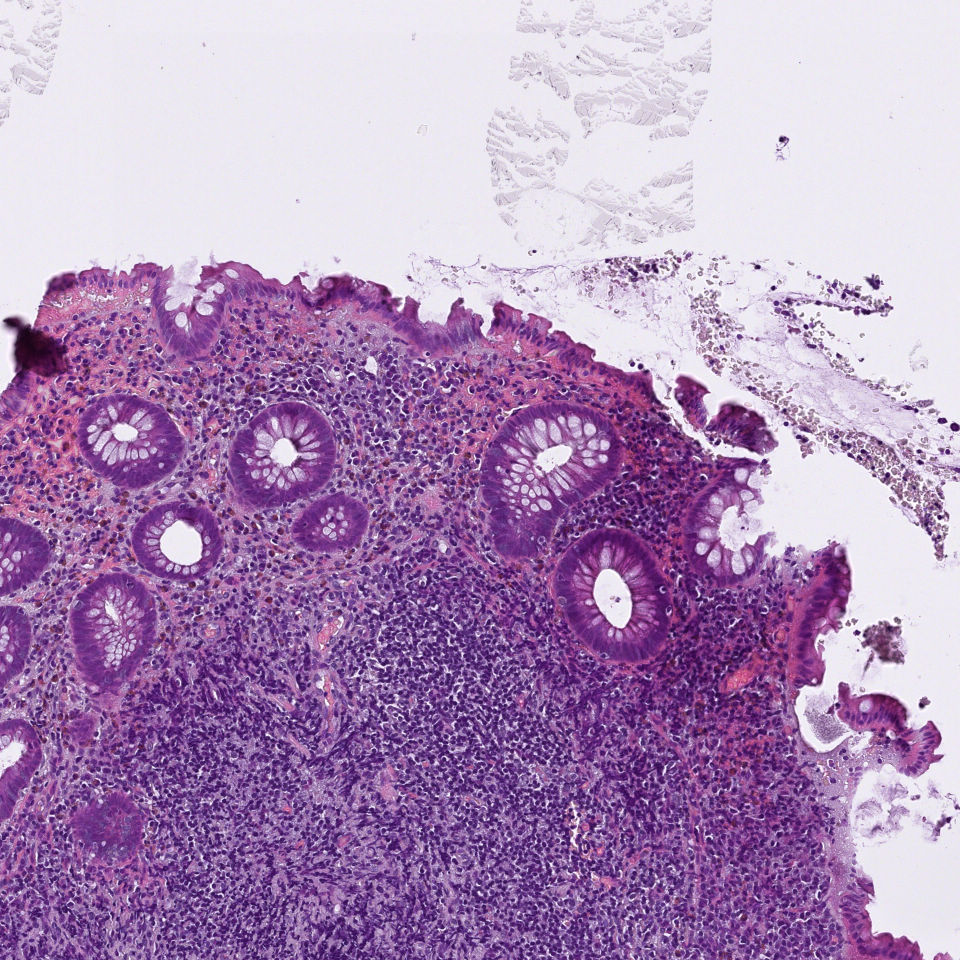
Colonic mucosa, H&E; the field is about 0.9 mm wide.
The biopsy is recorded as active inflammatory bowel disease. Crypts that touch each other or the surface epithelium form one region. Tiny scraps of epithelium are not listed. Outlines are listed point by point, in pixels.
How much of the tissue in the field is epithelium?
About 20%.
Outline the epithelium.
34,373 17,371 7,388 0,393 0,428 16,419 32,400 39,382
41,300 45,305 53,306 84,295 139,295 151,302 153,320 162,342 184,359 195,358 211,345 226,314 234,306 272,304 307,313 351,313 362,320 384,324 426,352 446,356 475,348 521,348 588,380 615,388 645,407 658,403 649,378 595,360 594,350 576,342 564,331 553,329 552,322 532,313 525,315 521,310 499,302 492,309 493,317 484,334 481,328 485,320 481,314 454,304 443,323 423,321 414,300 408,298 403,302 381,284 347,275 323,278 315,287 309,288 298,278 282,283 265,278 249,265 227,261 203,270 188,304 181,302 169,308 174,299 170,293 175,283 172,270 154,263 140,263 128,273 96,266 53,279
678,379 673,397 687,421 696,430 724,436 735,447 760,456 773,448 774,438 764,419 756,412 733,402 726,402 708,419 709,412 703,399 708,390 691,378
113,393 77,421 76,444 100,476 137,490 171,474 186,446 164,409 135,395
172,501 157,506 138,522 132,534 132,548 148,571 162,579 187,584 204,578 217,564 225,540 207,509; excluding 177,521 193,528 200,536 201,557 189,565 172,561 161,549 163,534
320,413 300,403 274,405 239,433 230,450 239,505 249,511 271,509 325,485 338,454 334,434; excluding 280,439 287,439 298,454 296,459 288,466 279,464 271,457 271,451 275,443
366,509 343,493 327,496 298,518 292,536 300,546 316,553 344,551 358,544 367,530
597,411 569,402 536,403 511,417 488,446 480,486 488,533 500,555 514,561 540,555 561,516 615,477 623,445; excluding 569,446 572,449 572,453 568,460 561,465 557,465 551,471 546,472 536,464 538,454 546,449 559,445
746,456 728,461 691,507 682,526 683,553 699,579 721,588 745,583 757,573 766,557 768,539 765,535 736,551 728,548 719,535 722,518 729,507 736,506 738,512 743,513 761,496 751,484 759,462
9,605 0,606 0,693 23,671 33,640 27,615
0,516 0,597 37,581 50,564 53,555 49,543 39,530 13,517
127,573 94,580 78,595 70,617 79,675 104,696 116,695 133,676 157,634 148,588
595,531 559,564 557,605 590,650 616,662 642,662 657,654 669,633 670,588 637,538; excluding 605,569 614,571 621,578 630,594 630,616 623,627 614,625 599,608 594,596 596,580
836,543 819,554 800,604 790,646 789,690 793,694 804,686 816,687 822,682 826,669 817,637 840,624 847,611 852,572 845,552
23,719 9,719 0,723 0,753 12,742 23,745 18,759 0,778 0,824 11,816 22,791 44,757 39,734
91,715 82,715 73,722 70,726 70,732 73,736 80,740 84,740 92,736 96,730 97,722 95,718
840,688 838,700 833,706 844,723 859,732 873,732 884,739 906,741 909,744 909,753 897,769 898,772 916,778 940,760 942,756 936,754 935,750 941,744 942,737 934,723 928,722 919,728 909,725 908,710 892,696 880,693 855,694 846,686
112,793 80,812 73,820 72,827 77,844 85,854 104,864 121,864 137,850 144,832 144,821 141,812 130,800
853,863 836,911 851,943 852,959 925,959 920,947 907,938 872,931 866,906 875,892 874,883 857,863